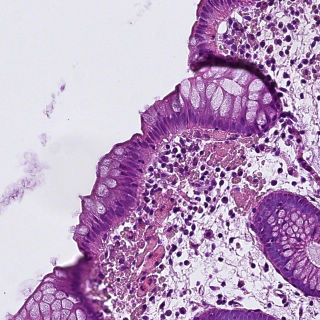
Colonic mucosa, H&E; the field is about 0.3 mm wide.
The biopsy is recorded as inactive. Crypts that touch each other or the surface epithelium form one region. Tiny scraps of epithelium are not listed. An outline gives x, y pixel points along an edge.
Epithelium:
255,0 200,1 188,41 192,75 142,114 139,132 99,161 74,228 80,254 50,273 12,319 110,319 89,297 88,281 106,240 133,212 147,166 163,144 183,130 259,137 276,125 283,105 275,82 251,62 221,52 221,25
275,191 255,209 252,228 283,278 319,299 319,208 302,195
194,318 194,319 280,319 273,315 267,314 261,310 242,308 235,309 213,308 199,314
Epithelium makes up about 35% of the tissue, in 3 regions, 3 cut by the border.